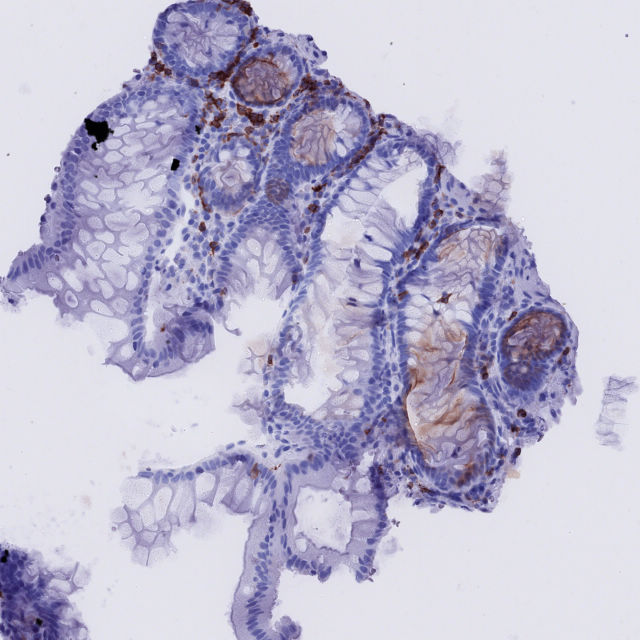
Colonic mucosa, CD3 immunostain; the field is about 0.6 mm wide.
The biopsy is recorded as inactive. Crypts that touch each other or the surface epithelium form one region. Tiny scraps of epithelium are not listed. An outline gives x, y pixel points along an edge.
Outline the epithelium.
131,84 77,130 40,241 13,260 0,287 8,295 49,297 60,315 79,322 89,315 122,322 125,334 109,345 106,361 135,382 175,374 211,353 215,325 225,326 231,307 260,283 273,300 290,296 265,357 272,410 303,454 279,469 243,451 181,468 146,467 131,478 148,489 146,498 122,510 133,528 145,509 161,505 153,524 166,537 194,526 199,512 216,504 247,516 230,626 237,639 299,639 297,622 274,618 284,571 323,582 345,567 358,583 377,571 393,474 382,462 364,467 385,378 384,303 394,267 422,233 440,192 440,156 417,136 367,154 317,215 303,266 293,235 296,191 352,158 370,130 366,107 349,95 306,102 274,145 263,195 224,243 212,297 186,288 179,307 155,314 148,338 150,289 185,210 182,186 201,110 184,88; excluding 304,491 332,491 339,494 349,504 353,517 349,537 344,546 333,547 329,544 318,544 298,529 297,509; excluding 321,318 329,324 328,330 332,339 331,355 338,369 335,376 338,385 329,392 327,399 320,406 308,411 297,403 287,401 285,388 296,383 305,384 313,372 311,357 322,331 318,322; excluding 335,209 337,209 347,219 342,223 343,229 339,230 341,233 341,238 339,242 335,242 329,238 323,237 327,223 334,217; excluding 424,167 424,175 417,184 415,215 408,221 383,197 382,192 388,185 403,177 412,169
239,0 192,0 164,11 153,30 153,43 164,63 192,76 225,69 243,52 252,32 251,13
297,51 284,44 255,51 241,63 231,81 237,98 256,107 283,102 298,86 304,63
242,133 222,138 206,150 197,173 205,200 227,215 240,212 252,198 262,171 259,148
503,213 446,225 397,285 403,441 441,489 469,485 496,457 496,425 474,360 480,323 520,241
561,311 532,307 516,317 502,333 499,343 500,372 506,393 512,401 528,403 533,399 548,375 552,360 566,346 570,328
0,544 0,632 6,639 91,639 82,612 70,599 85,587 78,573 66,563 46,560 34,547
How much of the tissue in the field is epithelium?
About 70%.